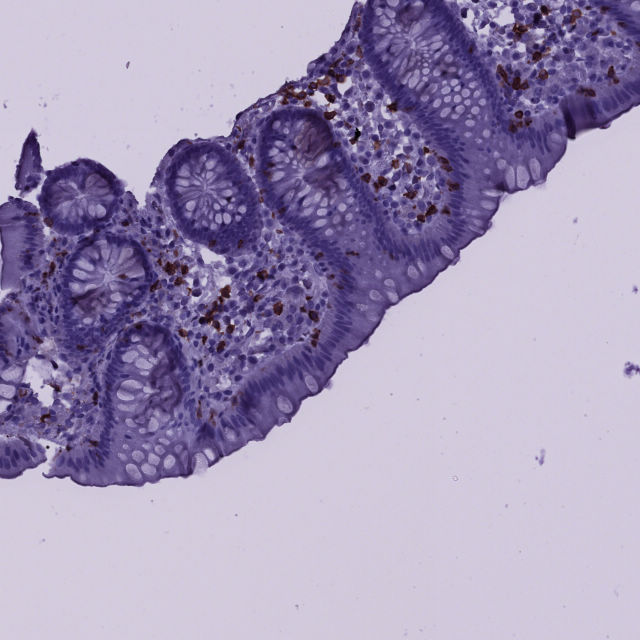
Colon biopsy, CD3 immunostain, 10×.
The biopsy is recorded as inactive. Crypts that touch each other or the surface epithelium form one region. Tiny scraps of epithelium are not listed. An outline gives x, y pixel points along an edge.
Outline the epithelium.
(639, 0) (589, 0) (632, 39) (638, 62) (557, 113) (526, 120) (507, 111) (474, 39) (445, 0) (368, 0) (359, 32) (365, 59) (392, 105) (441, 154) (446, 195) (439, 217) (403, 234) (319, 112) (275, 111) (259, 134) (257, 177) (271, 208) (327, 270) (320, 327) (251, 374) (214, 412) (197, 395) (170, 331) (141, 321) (114, 346) (98, 428) (58, 453) (52, 471) (85, 486) (141, 487) (209, 468) (290, 420) (394, 307) (459, 259) (507, 196) (544, 182) (578, 132) (639, 105)
(32, 131) (15, 170) (19, 195) (0, 206) (0, 283) (18, 285) (43, 272) (43, 218) (63, 234) (92, 230) (68, 258) (57, 305) (58, 345) (69, 359) (85, 361) (144, 304) (156, 273) (136, 240) (97, 231) (119, 209) (122, 190) (113, 175) (89, 160) (46, 170)
(186, 147) (168, 167) (165, 180) (178, 226) (191, 240) (220, 254) (251, 251) (261, 236) (261, 215) (255, 191) (238, 160) (212, 142)
(10, 298) (0, 302) (0, 425) (13, 419) (22, 391) (31, 387) (28, 368) (42, 340) (39, 321)
(0, 436) (0, 477) (21, 475) (47, 460) (47, 448) (39, 442) (17, 435)
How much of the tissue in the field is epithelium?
About 60%.